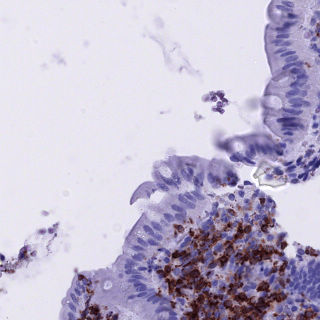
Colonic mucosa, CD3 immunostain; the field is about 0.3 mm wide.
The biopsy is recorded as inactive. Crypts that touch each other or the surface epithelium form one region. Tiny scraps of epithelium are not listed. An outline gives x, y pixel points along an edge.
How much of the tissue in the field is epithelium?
About 45%.
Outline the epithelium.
311,0 269,1 263,41 270,76 260,100 259,125 248,133 217,138 214,145 222,158 179,155 170,148 156,160 151,178 129,198 130,205 142,201 140,214 120,253 107,267 75,275 58,319 80,319 92,300 102,319 180,319 170,299 138,268 192,227 220,189 239,186 239,168 270,166 296,151 309,129 316,96 303,39
313,261 292,272 288,282 294,291 319,303 319,261